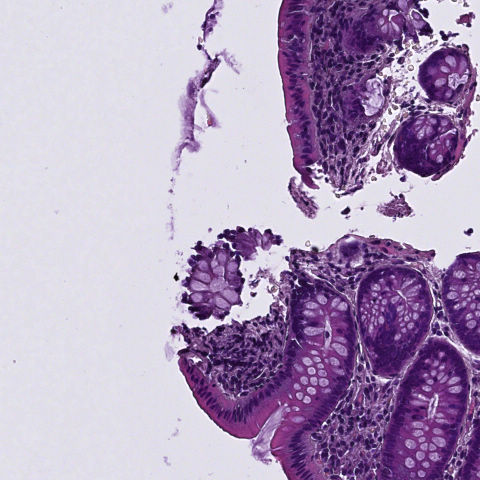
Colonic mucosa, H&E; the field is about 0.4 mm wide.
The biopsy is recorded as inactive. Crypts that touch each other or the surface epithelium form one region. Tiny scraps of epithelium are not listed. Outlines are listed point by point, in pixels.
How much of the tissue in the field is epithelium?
About 50%.
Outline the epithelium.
281,0 278,12 278,68 287,132 293,151 293,167 301,181 310,187 320,157 309,93 310,18 315,0
341,21 346,48 359,54 377,52 386,46 402,50 409,41 418,44 420,37 432,37 434,33 427,21 429,12 421,7 421,0 379,0 361,14
375,72 359,77 348,95 346,109 349,118 354,122 364,124 378,119 385,109 385,82
414,113 399,128 395,137 394,153 401,166 425,178 443,174 460,155 461,137 457,127 448,116
443,48 421,66 419,81 431,100 451,104 474,90 477,73 465,52 456,48
281,235 269,228 261,232 254,227 237,225 225,228 209,245 198,242 182,281 181,303 187,305 189,312 199,320 211,317 224,320 233,306 243,304 241,294 245,280 241,263 253,261 259,248 268,251 273,245 282,245
459,256 447,270 441,299 460,342 479,354 479,252
414,269 378,268 360,284 354,305 320,280 295,290 284,363 266,385 247,396 229,397 186,354 179,361 184,380 200,408 235,437 256,436 277,417 271,448 288,479 327,479 316,462 312,436 346,392 358,335 374,368 389,376 405,366 428,333 433,300 429,285
446,342 430,342 401,384 377,479 443,478 470,395 467,367
479,421 470,441 470,449 461,470 460,479 479,479